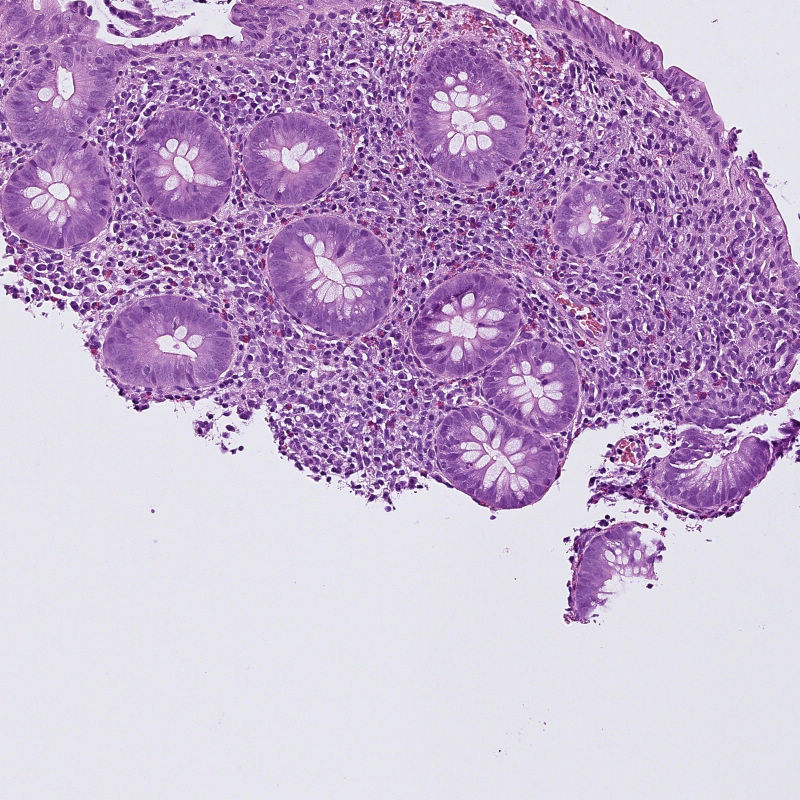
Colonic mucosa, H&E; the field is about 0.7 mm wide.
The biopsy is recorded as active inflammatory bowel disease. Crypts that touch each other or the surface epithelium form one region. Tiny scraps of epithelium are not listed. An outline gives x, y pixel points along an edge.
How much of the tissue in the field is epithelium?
About 35%.
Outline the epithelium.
6,221 23,237 57,250 83,245 101,232 112,210 111,181 85,132 108,105 121,69 133,58 184,51 243,53 265,37 286,3 358,8 379,0 242,0 230,16 240,28 237,41 208,34 133,47 97,38 98,25 82,1 70,2 62,10 57,0 7,0 2,14 9,33 26,44 52,42 54,47 6,102 15,136 43,146 11,176 0,205
103,0 110,14 125,24 135,28 126,35 114,25 109,24 107,29 117,37 127,37 129,39 145,38 157,32 167,32 182,24 182,19 179,17 156,15 148,0 133,0 133,11 120,9 115,6 111,0
165,112 151,122 139,145 135,175 147,202 164,217 189,222 206,219 220,208 230,190 230,152 203,115 188,110
317,117 279,114 251,134 245,169 260,195 281,205 299,204 335,178 342,146 336,133; excluding 306,144 307,147 305,151 297,159 299,166 298,170 293,171 287,168 283,164 282,160 283,149 285,148 291,150 298,144
455,40 420,67 411,121 423,157 438,173 480,184 517,160 527,131 525,95 495,54; excluding 452,115 455,111 467,112 476,122 485,122 489,128 487,131 475,130 466,134 459,130 457,125 452,121
493,0 508,16 540,30 559,30 620,65 647,73 706,135 719,164 727,167 733,162 739,131 724,127 701,82 677,66 665,68 659,46 640,33 624,32 622,26 576,0
290,225 273,241 268,257 270,278 284,304 305,323 329,334 350,337 370,330 388,311 394,291 394,268 384,245 338,217 307,217
602,183 583,183 574,189 556,214 555,237 576,254 590,256 602,252 624,229 626,201 613,187
750,154 747,157 746,173 756,200 757,214 767,228 774,262 779,269 789,306 799,320 799,266 792,257 784,220 773,197 761,181 758,160 752,160
107,334 106,361 122,379 142,387 204,387 219,379 233,357 227,324 182,296 141,300; excluding 157,339 163,336 170,336 184,343 195,354 195,356 191,357 186,354 165,352 160,349
467,273 429,299 412,339 423,362 442,376 462,376 494,361 483,393 513,422 484,408 455,411 437,435 438,464 478,503 520,509 549,490 559,465 554,449 527,429 546,434 564,429 579,403 579,377 558,346 531,340 509,349 521,320 512,290 490,273; excluding 486,445 491,449 495,451 498,451 501,455 504,456 508,460 514,468 514,470 511,472 505,467 503,467 501,469 498,476 493,480 488,486 485,485 485,477 490,467 493,465 496,461 486,450 485,448; excluding 455,317 463,318 466,315 470,316 469,321 476,329 475,335 472,338 452,334 451,322
799,420 792,417 779,430 784,437 770,442 750,436 739,444 734,435 690,428 681,433 682,443 666,457 651,458 646,470 647,485 686,508 706,509 731,502 764,479 775,463 792,450 799,435
682,423 722,429 727,423 740,424 757,413 735,401 703,399 689,407
633,522 624,522 600,534 582,556 574,586 579,617 585,618 596,608 606,582 614,575 629,574 644,578 653,575 656,557 641,540